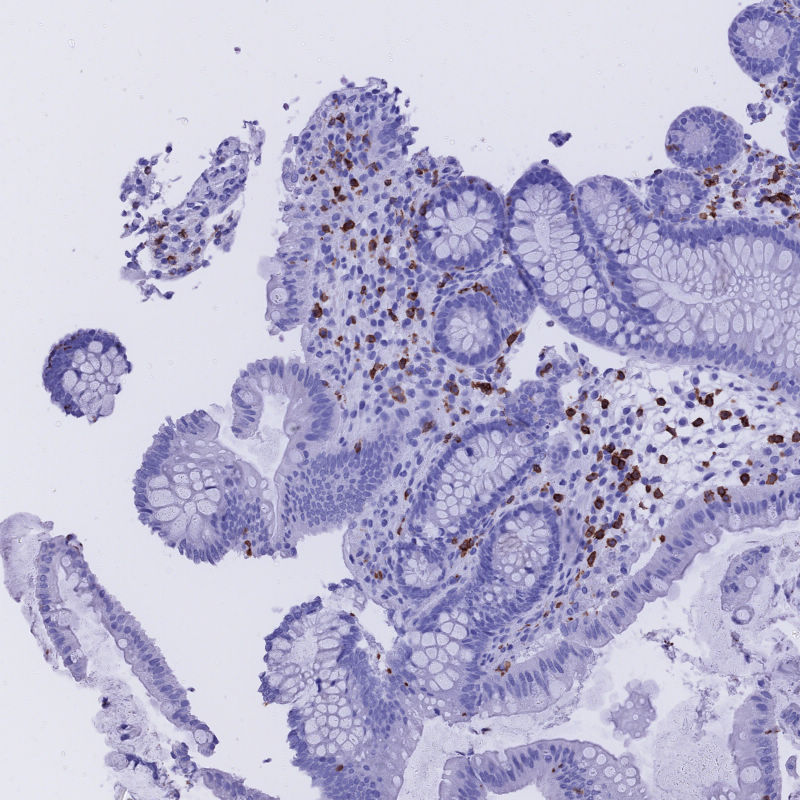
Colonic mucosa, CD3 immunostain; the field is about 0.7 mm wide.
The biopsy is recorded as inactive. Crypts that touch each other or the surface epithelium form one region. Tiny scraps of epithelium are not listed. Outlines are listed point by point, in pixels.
Epithelium makes up about 55% of the tissue, in 13 regions, 7 cut by the border.
Epithelium:
799,238 743,215 689,225 707,202 695,174 730,168 743,152 740,124 707,105 670,125 664,149 677,168 654,179 649,210 617,177 574,185 538,165 505,196 474,175 421,204 411,233 423,263 440,271 477,269 501,250 509,259 437,312 433,344 456,365 493,361 504,327 525,326 541,309 599,349 665,369 711,365 799,413
748,6 727,31 727,44 736,65 755,81 767,81 787,72 799,82 799,19 762,5
799,101 789,111 785,128 789,151 799,163
302,203 285,211 282,222 286,228 278,238 276,252 262,264 266,277 264,318 277,334 300,327 310,306 317,223
86,329 53,347 42,384 64,414 96,423 114,412 116,396 123,389 121,377 130,374 134,365 117,336
395,415 383,412 340,443 339,400 322,367 298,356 258,359 232,386 229,429 240,442 262,442 265,405 281,408 286,445 274,473 219,438 220,423 194,410 166,424 144,454 132,487 137,519 196,565 215,566 231,551 295,559 299,542 342,530 390,483 406,445
564,358 543,362 537,377 514,392 502,418 465,428 428,470 392,561 397,587 411,602 425,603 443,589 455,548 529,474 542,469 554,478 566,472 573,442 559,431 566,415 562,388 575,370
799,479 706,490 670,520 650,559 605,605 557,620 540,651 501,670 488,668 491,645 542,599 560,560 560,518 541,500 500,518 467,582 401,629 382,665 362,646 365,631 352,612 368,600 359,581 328,587 348,611 321,597 294,607 264,640 258,690 265,703 288,706 286,739 294,766 319,792 314,799 398,799 434,720 465,728 564,712 599,651 647,604 670,596 725,532 749,538 799,523
41,540 33,558 37,610 57,655 71,677 90,688 96,683 94,674 88,670 91,656 78,634 82,616 89,613 104,635 113,642 132,675 147,692 153,706 177,731 183,732 187,737 185,741 176,743 170,754 175,774 182,776 191,786 200,785 209,790 217,799 281,799 250,787 244,779 229,772 201,766 190,754 192,745 199,754 208,758 215,753 220,740 206,722 191,712 188,692 160,647 136,617 99,582 71,535 56,535
776,543 754,543 733,557 719,583 720,604 738,626 762,628 766,611 758,600 767,588 774,596 782,590 773,573 779,551
113,764 113,767 121,772 127,770 135,770 138,768 144,768 155,776 158,776 160,774 160,769 155,763 135,753 125,753 120,758 117,759
657,799 632,757 617,756 592,741 561,737 501,751 452,751 437,788 437,799 489,799 531,785 544,799
765,678 755,680 753,691 734,713 727,738 731,771 705,787 700,799 782,799 780,724 799,738 799,706 792,704 780,713 780,700